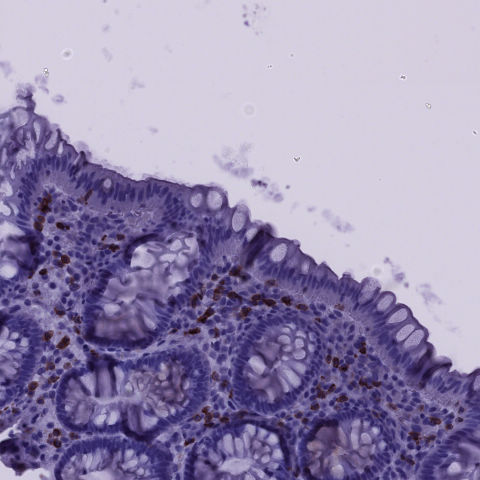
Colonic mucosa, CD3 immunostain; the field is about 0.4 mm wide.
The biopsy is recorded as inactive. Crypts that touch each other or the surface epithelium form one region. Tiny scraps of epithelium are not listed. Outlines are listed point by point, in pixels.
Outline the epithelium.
(0, 111) (0, 302) (40, 265) (42, 240) (34, 221) (48, 186) (98, 213) (150, 210) (149, 225) (127, 240) (88, 291) (82, 312) (87, 342) (123, 351) (151, 347) (195, 302) (216, 266) (230, 258) (272, 286) (350, 316) (410, 388) (458, 412) (458, 427) (419, 464) (417, 479) (479, 479) (479, 367) (464, 372) (439, 356) (428, 328) (393, 291) (371, 276) (357, 279) (319, 262) (298, 241) (255, 218) (248, 206) (233, 204) (218, 184) (133, 178) (96, 162) (40, 114) (25, 91) (17, 95) (18, 105)
(15, 307) (0, 311) (0, 410) (12, 404) (32, 380) (46, 344) (46, 332) (39, 321)
(208, 360) (192, 348) (168, 348) (133, 360) (96, 358) (66, 374) (55, 396) (62, 425) (131, 439) (76, 443) (53, 465) (54, 478) (170, 479) (171, 459) (152, 440) (207, 402)
(310, 320) (292, 313) (271, 315) (244, 337) (233, 362) (233, 397) (239, 405) (274, 413) (298, 401) (326, 363) (325, 339)
(184, 479) (291, 479) (292, 449) (282, 428) (235, 415) (225, 417) (192, 451)
(395, 439) (377, 416) (359, 409) (314, 421) (300, 444) (299, 467) (305, 479) (376, 479) (391, 462)
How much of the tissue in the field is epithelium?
About 65%.